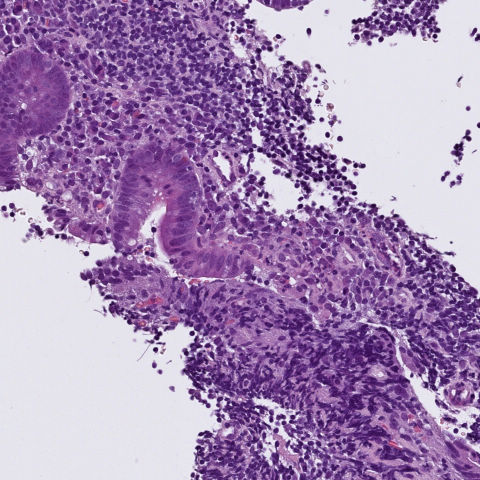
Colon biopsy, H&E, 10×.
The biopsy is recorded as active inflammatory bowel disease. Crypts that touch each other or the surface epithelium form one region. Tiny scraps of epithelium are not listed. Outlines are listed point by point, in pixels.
Epithelium makes up about 15% of the tissue, in 3 regions, 2 cut by the border.
Epithelium:
(33, 50) (15, 53) (0, 67) (2, 191) (19, 187) (21, 141) (51, 131) (64, 118) (72, 97) (64, 71)
(42, 210) (58, 229) (113, 247) (113, 256) (80, 272) (81, 280) (92, 286) (162, 279) (169, 274) (166, 266) (142, 257) (141, 229) (161, 207) (165, 210) (157, 235) (174, 270) (192, 279) (232, 279) (250, 275) (254, 269) (249, 258) (204, 246) (198, 239) (196, 197) (200, 186) (196, 172) (182, 151) (170, 145) (150, 143) (127, 161) (108, 224) (89, 222) (58, 205) (48, 204)
(449, 440) (445, 444) (445, 451) (462, 479) (479, 479) (479, 453) (463, 442) (454, 439)